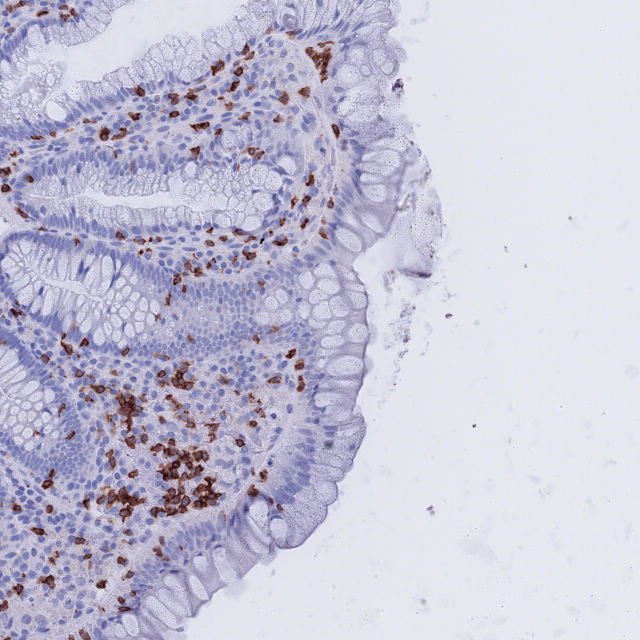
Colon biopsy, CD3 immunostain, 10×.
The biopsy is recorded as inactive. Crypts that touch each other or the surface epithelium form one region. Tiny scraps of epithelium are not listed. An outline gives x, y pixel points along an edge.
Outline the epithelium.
395,0 252,0 200,40 172,35 130,66 83,81 75,98 62,88 59,62 21,80 36,40 87,44 136,0 79,0 29,20 0,47 0,163 99,113 199,85 268,36 305,49 337,150 327,214 308,245 230,278 194,278 108,241 266,230 308,166 297,128 279,114 246,112 188,150 70,150 14,182 16,214 58,231 15,230 0,242 0,292 16,311 97,355 199,363 273,348 294,359 300,408 269,481 227,508 168,527 98,613 55,639 183,634 228,586 226,574 243,580 280,551 301,547 339,501 338,484 367,434 357,399 375,336 371,296 354,262 391,234 418,182 409,175 420,156 413,126 394,113 402,97 392,82 406,55 389,34 398,25; excluding 84,193 88,189 93,193 103,192 105,195 111,197 149,196 158,192 169,193 170,197 174,200 177,196 179,196 183,202 172,206 162,205 154,208 132,208 127,203 106,206 93,198 85,196
0,323 0,447 45,479 84,475 93,447 73,398
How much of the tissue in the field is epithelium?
About 60%.